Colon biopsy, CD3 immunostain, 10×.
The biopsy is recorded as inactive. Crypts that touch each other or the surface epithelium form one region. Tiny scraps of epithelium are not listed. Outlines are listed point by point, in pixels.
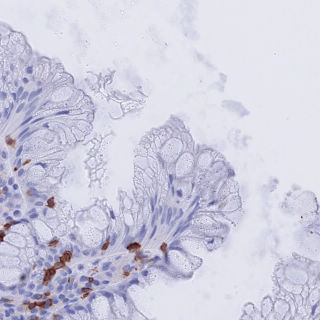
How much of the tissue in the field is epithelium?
About 70%.
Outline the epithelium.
0,21 0,136 11,150 25,213 0,230 0,292 21,296 75,261 155,247 130,278 47,319 151,319 132,297 135,288 151,285 159,275 172,282 191,279 203,259 185,243 211,253 226,244 244,217 235,168 210,145 187,145 173,154 160,146 134,167 131,193 118,192 117,211 105,197 75,209 60,190 78,169 68,154 81,142 73,133 73,111 82,91 61,62 34,50 23,32
239,319 319,319 319,302 313,304 303,314 290,300 267,296 258,307 252,302 246,304